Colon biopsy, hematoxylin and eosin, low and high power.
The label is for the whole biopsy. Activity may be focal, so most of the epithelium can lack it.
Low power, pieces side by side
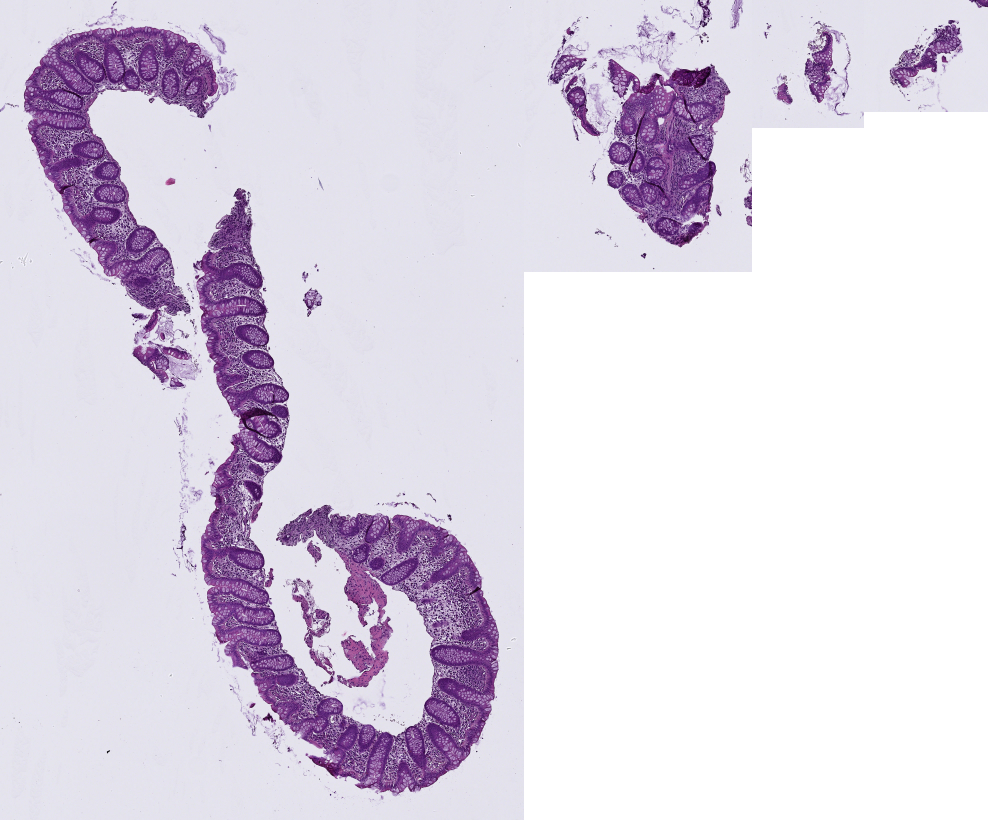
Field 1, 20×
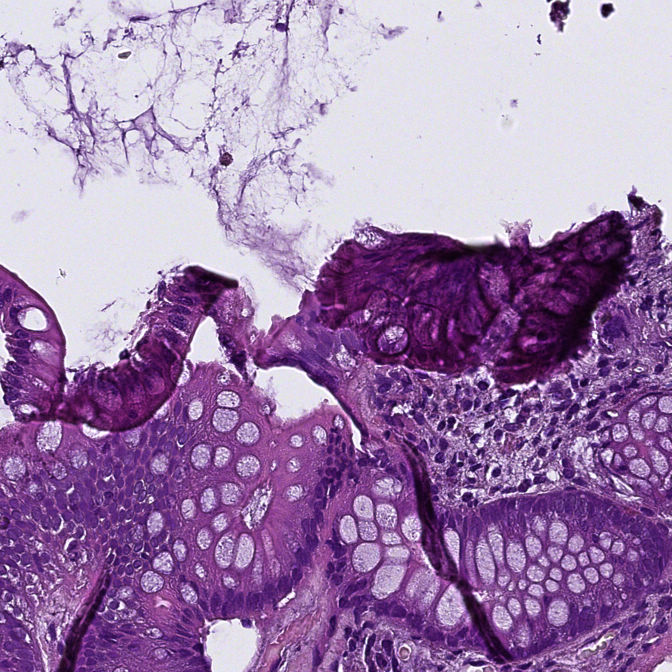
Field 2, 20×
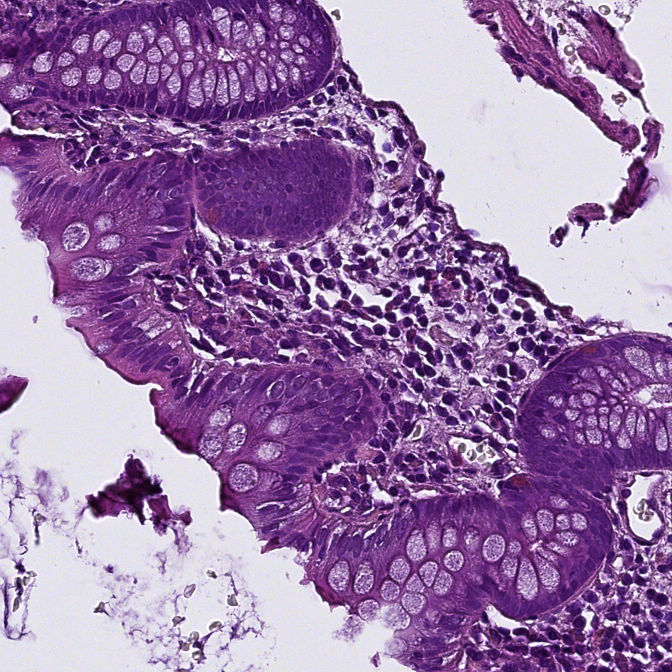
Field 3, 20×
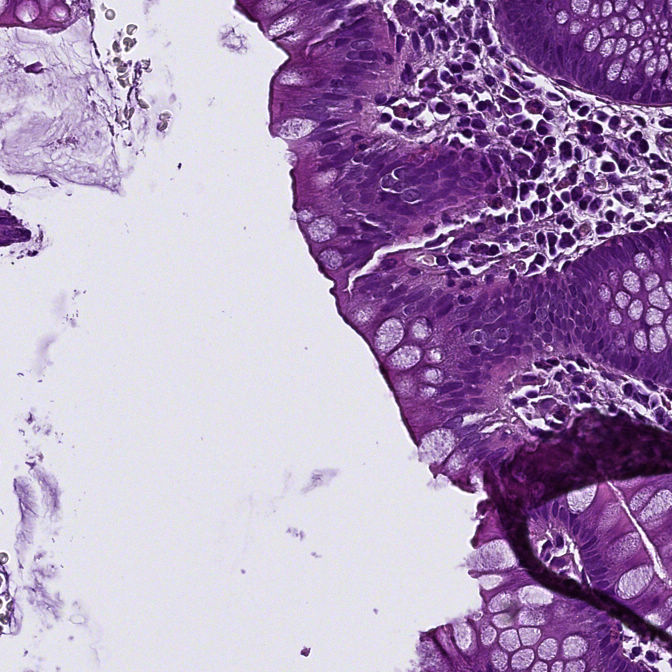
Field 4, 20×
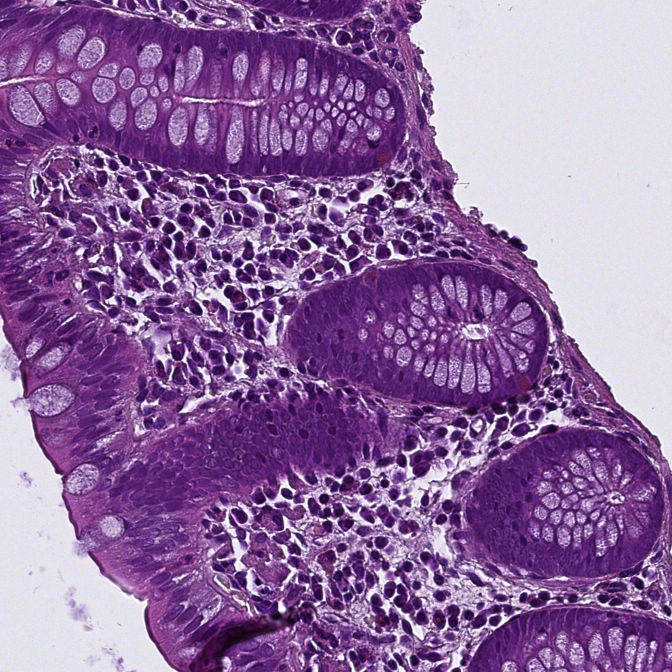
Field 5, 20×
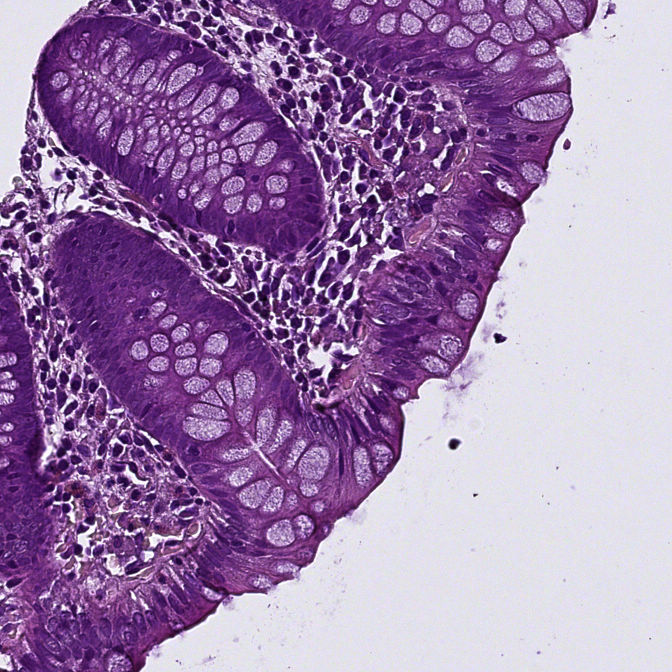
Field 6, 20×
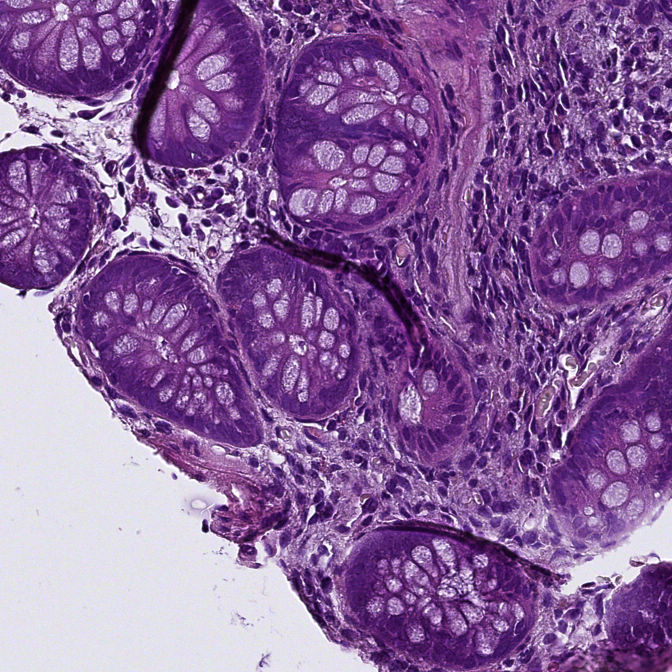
No active colitis: no neutrophils within the epithelium.